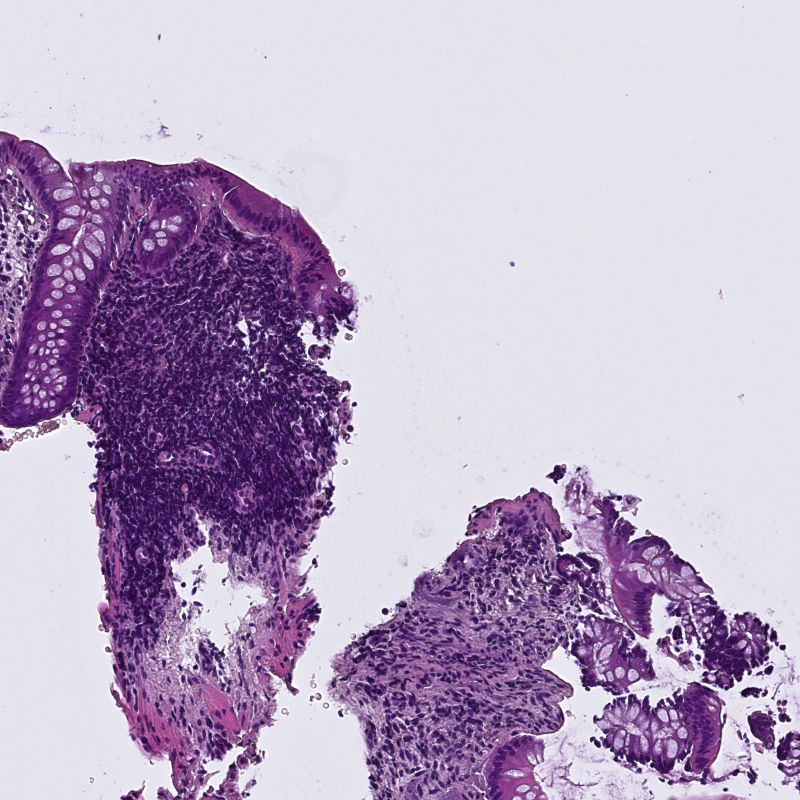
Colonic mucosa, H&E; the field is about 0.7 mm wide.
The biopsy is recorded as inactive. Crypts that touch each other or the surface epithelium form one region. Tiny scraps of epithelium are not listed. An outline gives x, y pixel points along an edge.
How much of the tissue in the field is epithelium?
About 25%.
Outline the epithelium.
(0, 130) (0, 177) (19, 173) (49, 222) (0, 400) (0, 424) (31, 427) (72, 404) (87, 325) (139, 204) (147, 212) (135, 249) (145, 268) (162, 268) (190, 242) (204, 212) (201, 190) (209, 187) (239, 225) (278, 239) (292, 252) (295, 294) (303, 311) (330, 322) (352, 312) (352, 294) (314, 229) (298, 211) (203, 160) (162, 165) (129, 159) (72, 163) (65, 169) (43, 146)
(594, 499) (622, 620) (588, 617) (571, 652) (586, 684) (618, 695) (601, 717) (602, 743) (629, 764) (663, 774) (684, 765) (714, 780) (723, 702) (711, 685) (727, 689) (765, 661) (768, 627) (750, 614) (729, 621) (665, 540) (635, 538) (609, 496); excluding (657, 595) (668, 601) (665, 609) (669, 617) (680, 620) (687, 643) (695, 640) (703, 651) (700, 664) (704, 670) (703, 678) (709, 685) (693, 684) (685, 691) (652, 706) (647, 698) (640, 699) (634, 695) (625, 697) (624, 694) (634, 683) (640, 680) (647, 682) (655, 677) (652, 661) (636, 637) (644, 639) (650, 636) (653, 629) (651, 606) (653, 596)
(562, 555) (557, 561) (557, 570) (573, 581) (580, 591) (598, 603) (604, 602) (607, 594) (601, 576) (601, 562) (584, 553)
(543, 740) (524, 735) (504, 741) (497, 747) (485, 768) (488, 799) (546, 799) (537, 780) (537, 768) (545, 758)
(755, 712) (748, 718) (750, 730) (762, 742) (765, 748) (771, 750) (775, 747) (776, 739) (773, 727) (776, 723) (771, 716) (763, 712)